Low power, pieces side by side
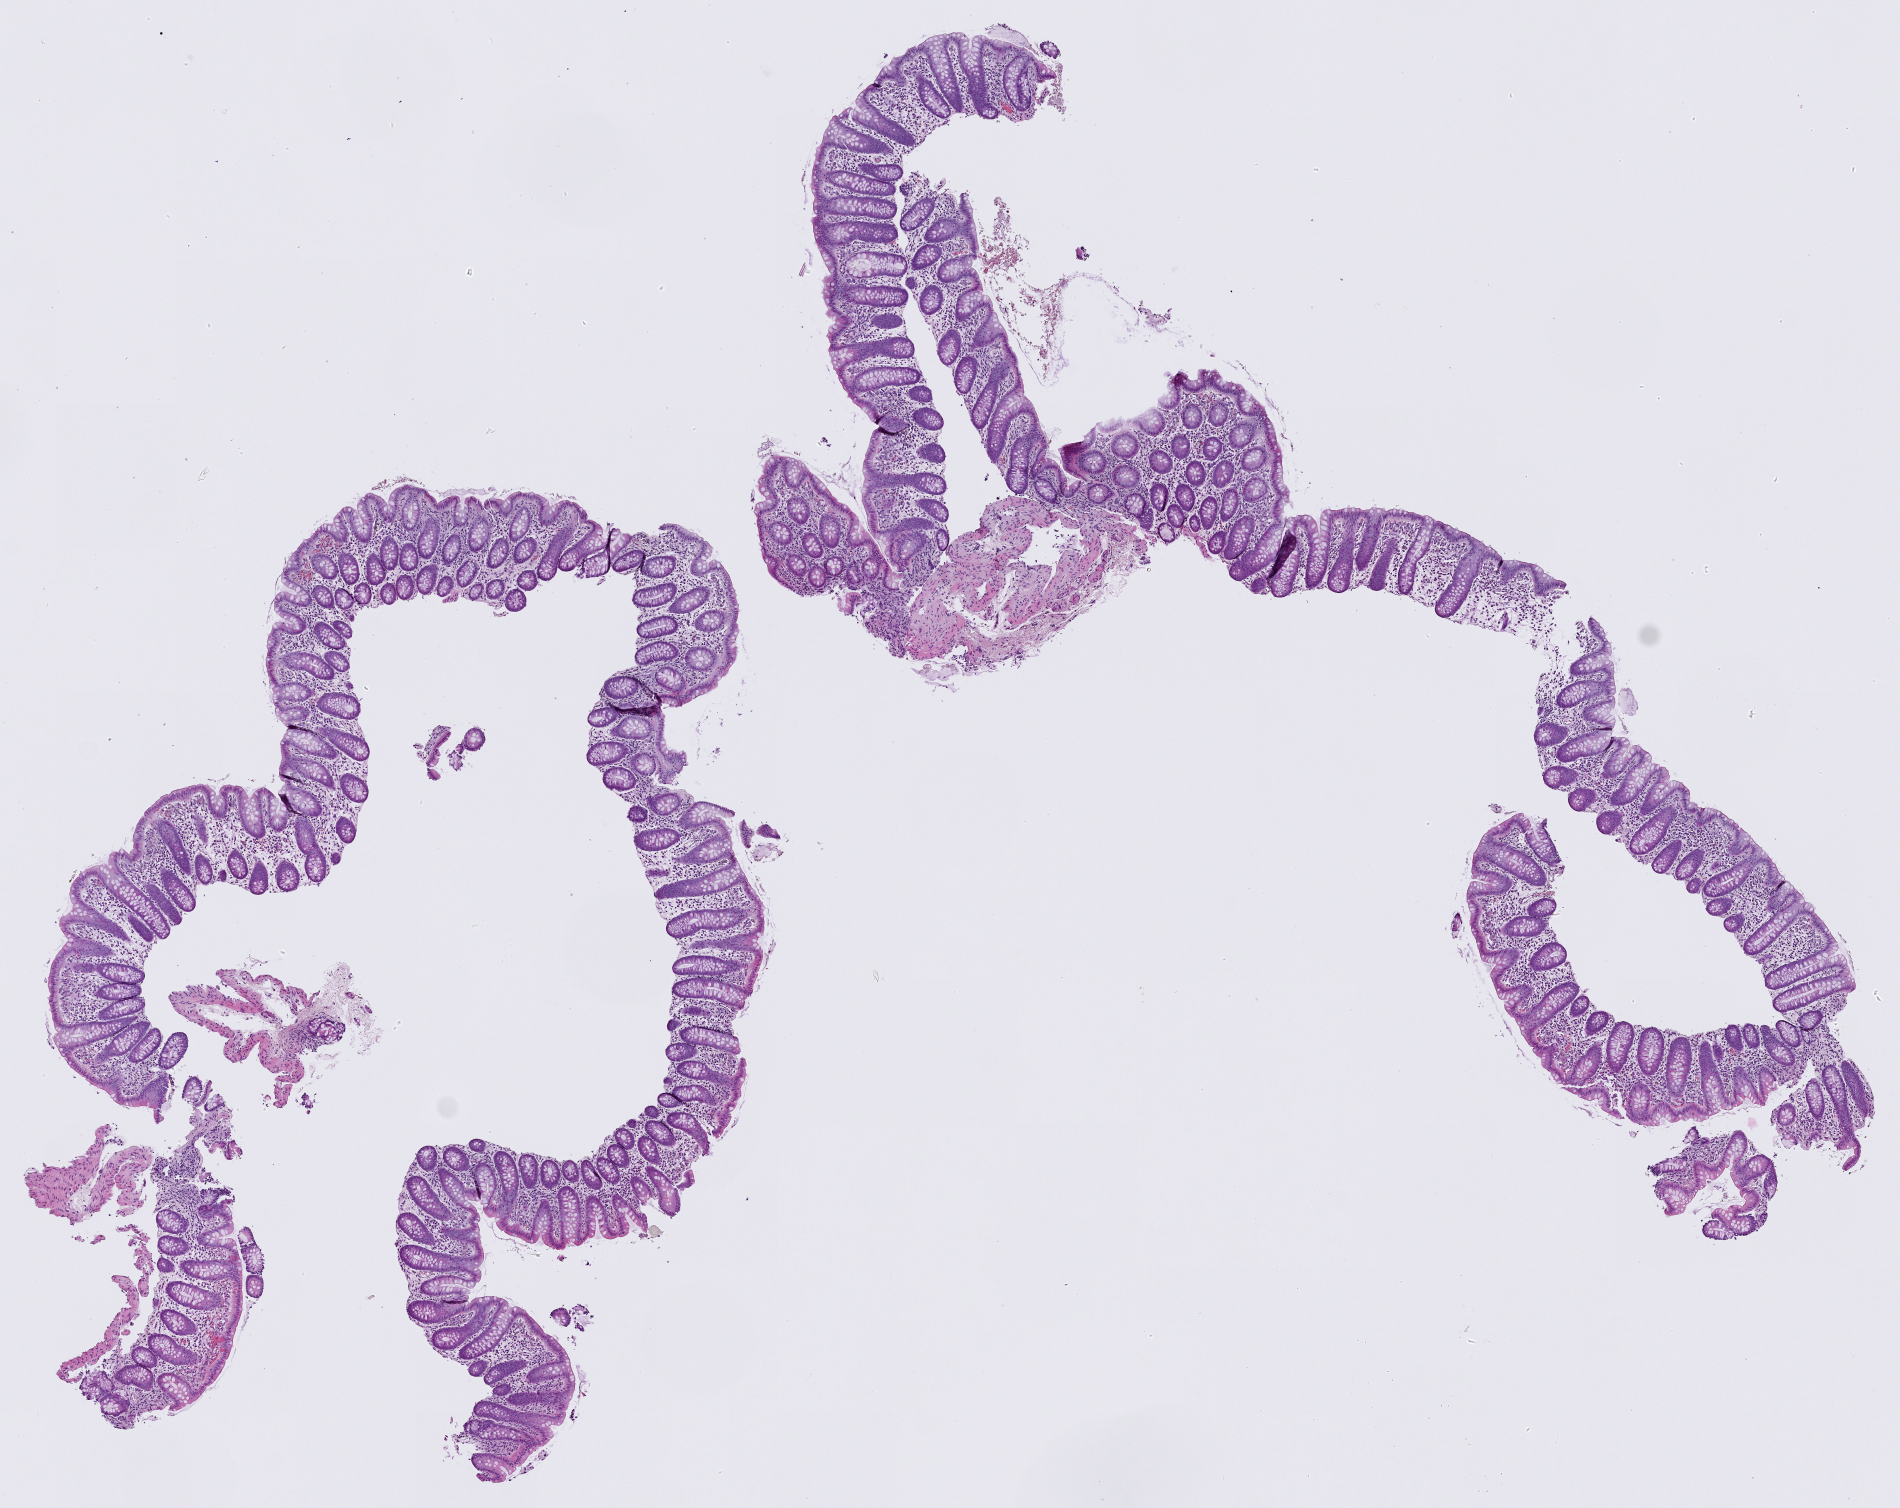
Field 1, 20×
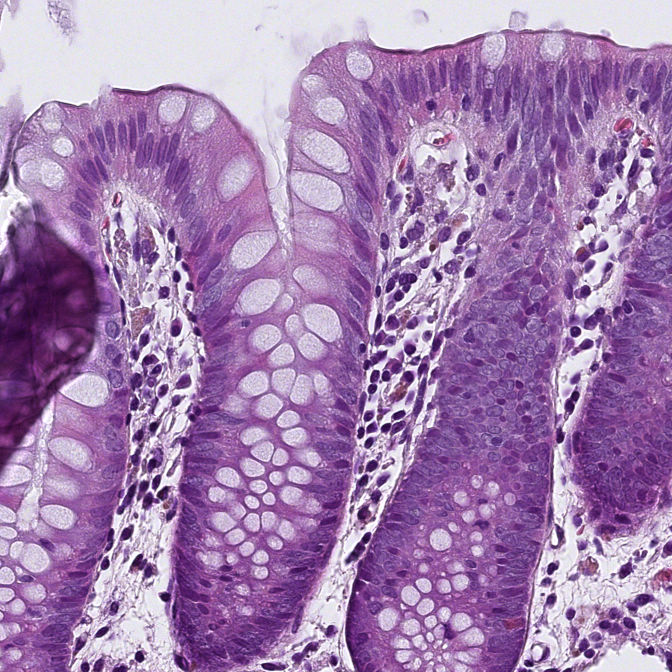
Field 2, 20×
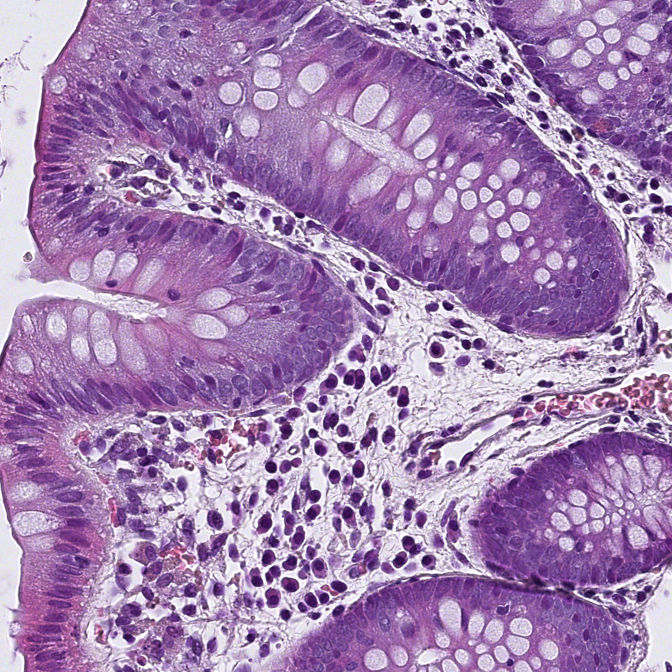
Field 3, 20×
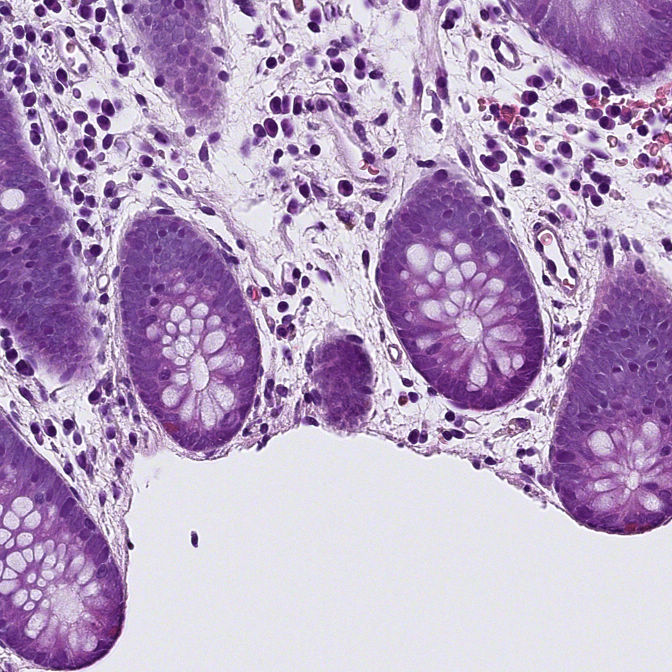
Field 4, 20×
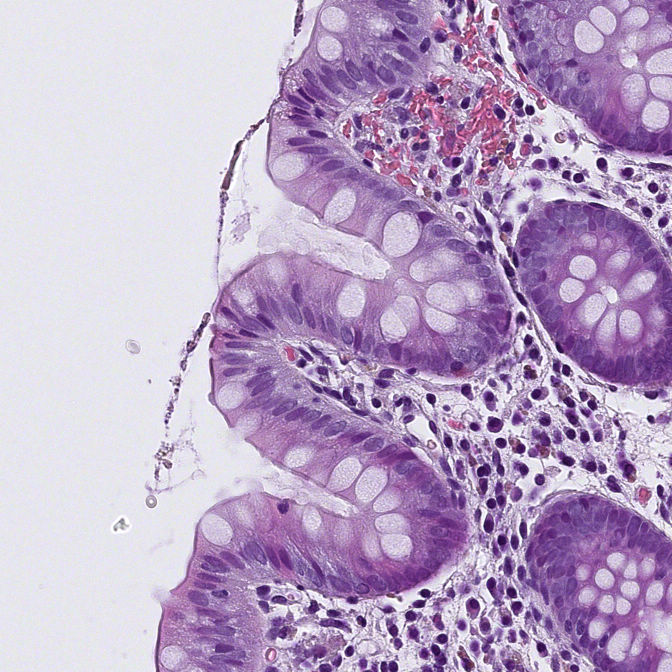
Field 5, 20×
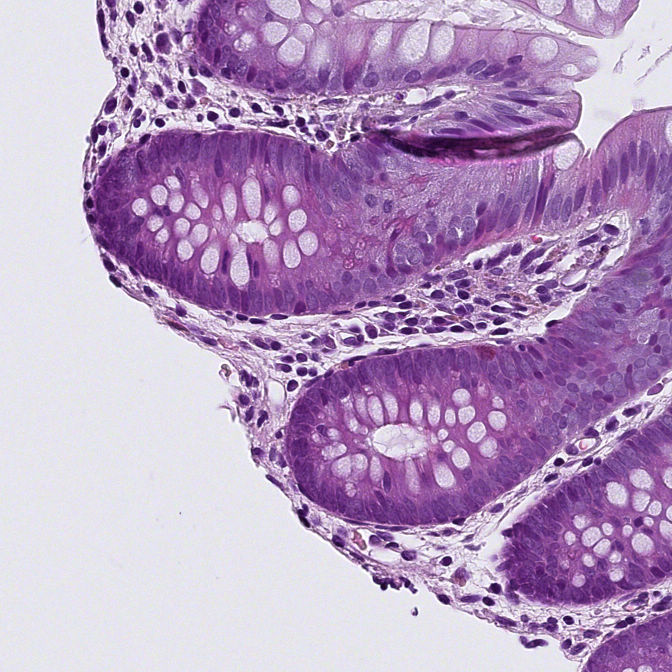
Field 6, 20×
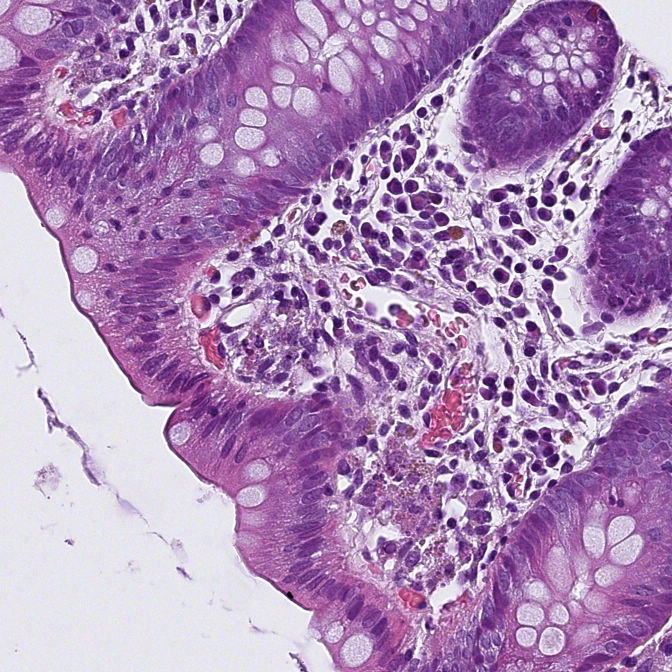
Colon biopsy, hematoxylin and eosin, low and high power.
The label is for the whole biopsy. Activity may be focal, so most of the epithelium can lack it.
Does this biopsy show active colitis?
Inactive: the epithelium is free of neutrophils.